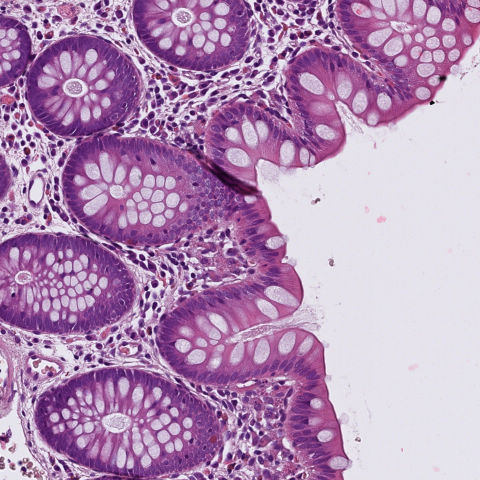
Colonic mucosa, H&E; the field is about 0.4 mm wide.
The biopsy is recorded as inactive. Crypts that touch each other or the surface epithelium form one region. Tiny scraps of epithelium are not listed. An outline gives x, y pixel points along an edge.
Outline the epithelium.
0,15 0,88 14,81 27,67 33,49 27,28 17,19
103,38 80,35 60,40 40,56 27,76 26,98 33,115 57,135 75,138 126,119 139,104 143,84 137,68
479,0 338,0 345,35 382,76 338,51 316,47 286,74 291,126 247,101 230,101 209,123 204,155 194,158 145,137 107,135 80,144 63,171 70,211 113,242 156,247 212,223 235,228 254,274 181,303 163,317 157,344 174,371 199,384 291,381 295,395 286,430 307,479 345,479 350,461 330,399 323,344 301,327 278,325 299,309 305,293 287,239 259,189 258,165 307,169 335,156 347,139 341,106 374,129 395,125 431,102 477,40
134,0 139,38 171,65 209,73 227,68 248,49 250,14 242,0
0,244 0,319 9,325 78,335 117,322 135,304 133,274 95,242 24,233
34,412 35,426 49,447 105,474 93,479 155,479 186,472 212,459 222,442 220,425 206,403 163,377 134,367 75,376 46,391
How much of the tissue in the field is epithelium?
About 65%.